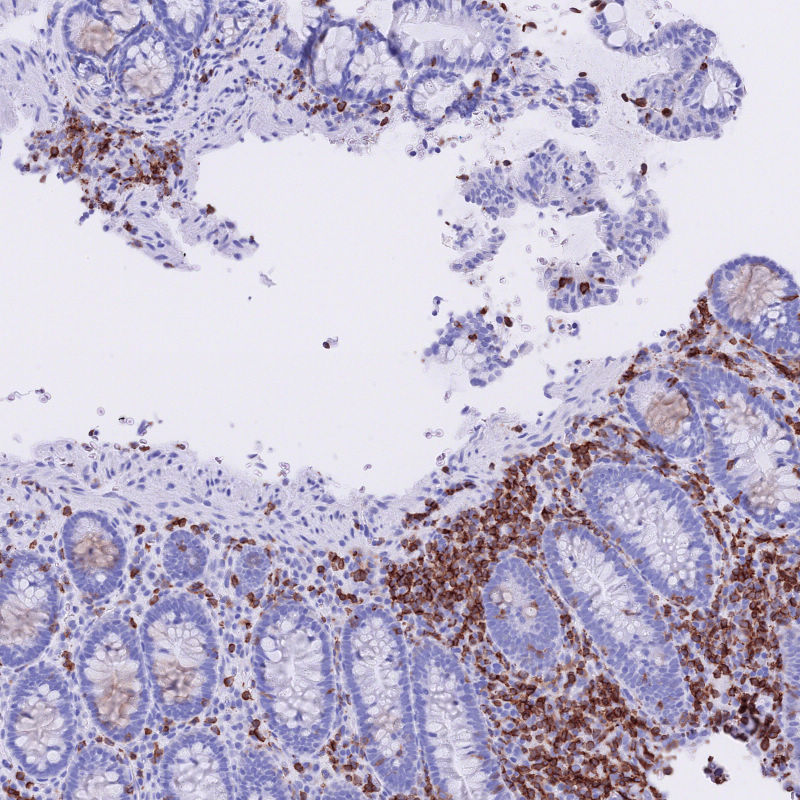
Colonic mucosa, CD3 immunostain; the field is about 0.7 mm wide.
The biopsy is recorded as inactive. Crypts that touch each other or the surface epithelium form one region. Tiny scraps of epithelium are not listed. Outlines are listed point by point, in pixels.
Epithelium makes up about 45% of the tissue, in 23 regions, 11 cut by the border.
Epithelium:
73,75 91,93 130,106 171,97 183,79 183,51 208,30 215,0 188,0 188,10 177,0 77,0 61,22
279,49 319,92 346,101 389,100 415,69 406,109 417,123 439,127 478,108 481,91 463,76 503,65 519,42 519,25 489,0 395,0 385,35 369,19 342,18 330,0 307,0 304,6 319,13 303,15 303,39 285,25; excluding 400,28 405,23 417,20 420,11 423,9 425,13 420,22 435,22 443,26 460,28 466,33 469,44 464,45 462,39 456,37 453,38 451,43 446,47 444,46 444,39 429,41 423,44 423,55 417,59 414,55 414,51 420,45 420,43 415,39 412,39 411,42 408,43 407,39 409,35
578,79 569,87 573,120 579,127 589,128 595,123 595,119 591,118 586,111 581,110 579,105 589,106 598,97 598,89 586,79
600,0 589,24 606,48 634,59 664,57 668,64 666,72 643,77 624,93 625,100 637,110 639,125 671,141 718,138 722,125 741,106 746,89 731,63 710,56 717,41 715,32 693,20 681,20 649,33 643,41 627,26 625,15 609,21 604,11 614,1
506,234 498,226 494,226 489,230 490,236 482,240 481,247 471,251 470,249 474,243 483,236 482,233 475,235 469,243 464,242 462,244 461,251 464,254 461,258 452,261 449,264 449,268 454,272 462,272 464,275 473,275 473,272 485,261 493,260 493,257 498,253 498,248 505,240
460,177 465,201 479,206 494,221 514,215 519,202 537,208 555,207 566,219 599,211 594,225 605,247 596,250 584,266 555,262 542,280 548,303 556,311 613,303 618,295 615,286 635,273 655,253 656,243 670,233 667,214 658,207 660,200 647,187 646,176 635,174 629,179 632,189 624,197 634,203 620,214 599,194 596,163 561,149 552,139 530,152 517,172 504,160
711,275 708,295 725,327 767,352 799,354 799,286 787,269 767,257 745,254
478,310 462,315 453,322 445,335 425,350 424,357 447,364 450,353 456,350 456,341 464,340 467,356 475,363 469,369 469,380 475,387 483,388 498,378 512,362 502,355 504,343 485,320 484,312
632,375 627,410 658,450 703,457 714,480 756,522 779,532 796,527 799,446 789,422 756,388 700,362 682,366 684,382 652,367
79,510 62,529 66,562 78,589 99,599 119,586 127,561 127,545 122,532 107,517
588,474 583,500 589,514 674,605 707,605 714,589 711,547 685,493 638,467 610,465
23,551 7,560 0,583 0,659 12,667 30,666 10,701 6,743 30,775 48,778 73,754 76,720 73,695 59,670 33,664 58,630 60,584 44,558
184,593 154,605 140,637 118,619 98,624 78,656 80,691 92,720 119,742 134,739 145,723 149,679 160,707 175,719 200,714 215,692 216,629 202,605
179,530 168,538 163,552 163,564 171,577 180,581 191,581 203,573 209,559 209,550 195,535
261,547 251,546 235,566 232,584 240,596 252,593 263,584 271,567 271,557
290,597 261,614 251,664 269,725 287,748 308,755 329,735 333,721 332,650 312,608
357,607 342,633 344,680 365,755 384,783 414,793 421,746 439,799 512,799 457,658 430,642 410,658 397,617 375,604
506,559 483,585 486,623 496,643 522,666 547,669 558,660 559,618 552,596 534,568 521,559
556,524 544,554 566,604 635,698 678,720 688,708 680,660 655,598 609,541 579,522
782,623 777,629 777,644 783,665 782,708 786,735 799,774 796,791 799,799 799,635 789,623
63,786 63,799 134,799 134,788 120,757 102,747 83,752
165,751 160,770 164,799 197,799 198,787 205,793 201,799 292,799 274,760 250,745 239,758 238,787 225,747 209,733 185,733
324,799 364,799 359,791 355,788 341,783 335,783 326,791 326,794